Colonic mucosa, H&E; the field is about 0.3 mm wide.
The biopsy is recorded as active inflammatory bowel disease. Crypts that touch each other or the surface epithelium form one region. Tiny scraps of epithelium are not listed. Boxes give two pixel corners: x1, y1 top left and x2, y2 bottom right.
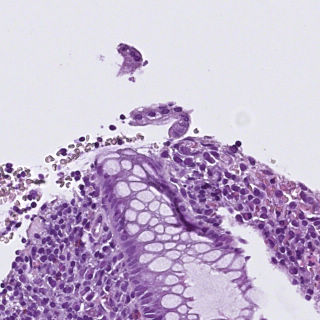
Epithelium:
x1=117 y1=43 x2=147 y2=75
x1=130 y1=101 x2=191 y2=142
x1=93 y1=148 x2=260 y2=319
Epithelium makes up about 30% of the tissue, in 3 regions, 1 cut by the border.